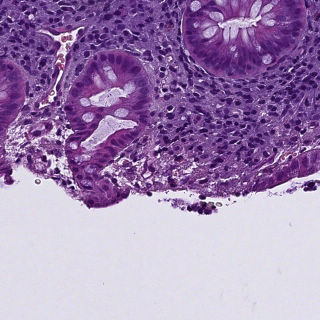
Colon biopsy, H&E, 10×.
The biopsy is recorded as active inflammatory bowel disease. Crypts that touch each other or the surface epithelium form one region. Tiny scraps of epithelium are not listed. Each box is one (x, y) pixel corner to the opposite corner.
Epithelium:
(0, 59) to (24, 184)
(65, 52) to (152, 209)
(183, 0) to (305, 79)
(253, 148) to (319, 193)
Epithelium makes up about 35% of the tissue, in 4 regions, 3 cut by the border.